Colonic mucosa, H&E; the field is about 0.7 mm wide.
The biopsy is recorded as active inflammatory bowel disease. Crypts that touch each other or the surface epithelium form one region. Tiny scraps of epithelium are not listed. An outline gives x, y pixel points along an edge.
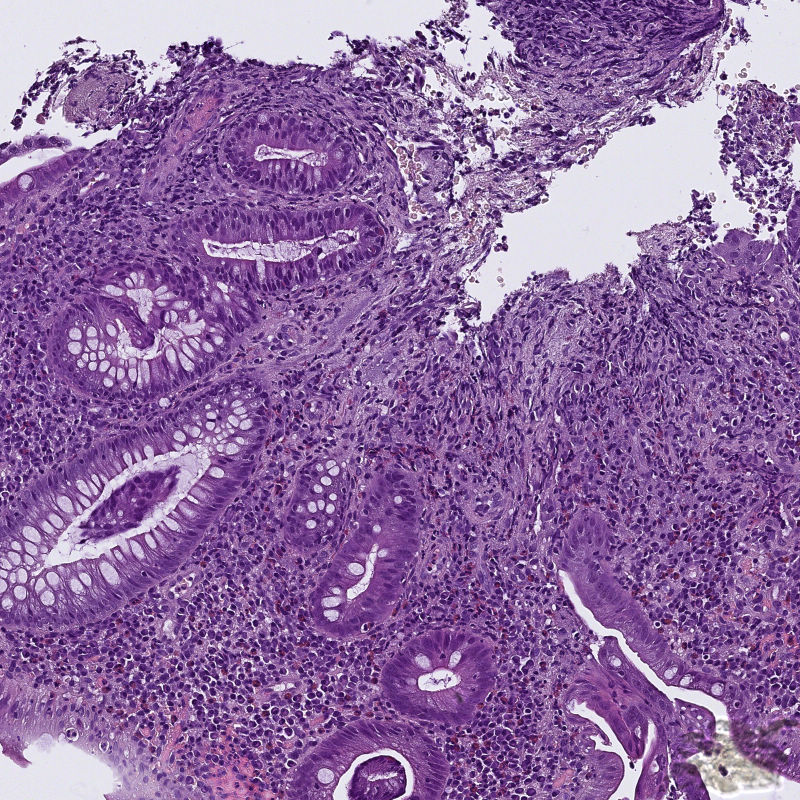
Epithelium:
223,146 235,178 264,191 326,193 347,178 353,165 351,145 330,127 286,112 258,112 237,126
88,149 84,146 73,148 70,140 57,135 25,138 19,145 9,141 0,144 0,167 12,158 35,150 58,149 62,152 43,164 22,172 0,187 0,224 20,204 56,186 66,174 81,163
381,223 350,201 279,210 223,204 183,215 168,242 193,275 162,262 102,269 55,319 49,360 88,396 166,398 221,364 257,328 270,298 366,267 385,246; excluding 341,237 340,247 338,249 325,251 321,248 315,248 310,253 295,260 271,261 264,258 245,259 212,256 207,250 208,243 223,245 260,244 264,246 271,244 294,245 324,239 332,235 339,235
799,195 788,213 786,228 777,234 777,244 758,241 750,234 734,229 721,242 712,244 710,252 729,261 759,264 766,275 778,278 783,273 785,259 788,256 799,256
265,377 222,379 25,489 0,518 2,622 83,625 184,562 257,466 273,414; excluding 207,451 208,465 201,476 188,489 184,497 150,530 126,538 122,544 119,543 96,558 84,558 52,567 45,566 44,556 51,552 63,533 86,511 89,510 90,514 79,527 85,538 98,543 136,529 156,510 168,503 177,492 181,471 179,466 171,465 166,468 142,471 113,490 108,497 102,499 106,487 133,466 157,457 168,456 170,453 180,452 187,447 202,447
334,454 315,457 301,469 285,511 283,538 304,554 318,549 335,534 347,516 353,480 344,461
402,470 378,473 363,493 357,528 310,598 315,623 333,636 352,637 380,623 399,599 421,545 424,505 415,479
419,637 387,664 381,679 384,694 405,716 465,723 494,686 489,646 467,631
580,516 567,533 558,565 595,620 619,632 628,648 666,685 698,691 726,708 734,747 752,765 799,782 799,738 767,724 739,684 693,670 603,567 614,539 609,526 595,513
607,635 597,659 577,675 560,705 566,719 579,727 576,741 590,770 590,783 579,799 610,799 625,774 619,754 596,746 596,737 604,746 611,744 607,734 569,709 581,704 605,722 631,760 643,756 649,724 654,724 656,739 644,761 634,799 663,799 670,789 685,799 711,799 697,766 688,759 713,747 715,716 701,705 671,700 657,691 617,637
0,671 0,743 5,755 21,763 24,750 39,744 44,735 63,737 97,753 113,771 117,784 105,799 164,799 145,752 99,707
287,791 287,799 334,799 340,779 357,758 369,755 346,786 349,799 439,799 449,767 439,745 421,730 361,720 325,740
Epithelium makes up about 25% of the tissue, in 12 regions, 7 cut by the border.